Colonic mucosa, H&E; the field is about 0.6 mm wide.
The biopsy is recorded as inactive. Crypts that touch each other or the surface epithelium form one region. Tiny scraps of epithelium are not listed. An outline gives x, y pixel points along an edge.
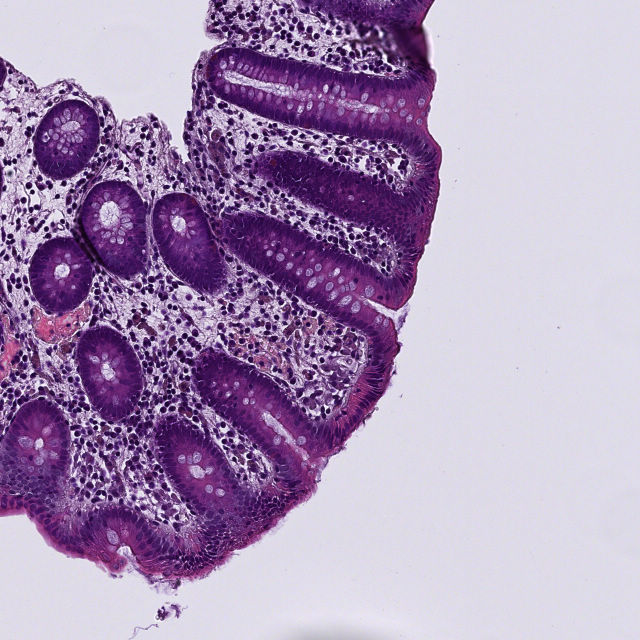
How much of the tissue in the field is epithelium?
About 50%.
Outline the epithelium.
435,0 301,0 363,34 385,32 405,61 396,77 338,71 243,47 223,48 206,64 206,80 224,101 288,126 389,142 411,158 412,172 399,190 295,151 265,153 254,164 256,173 304,204 382,230 396,257 388,272 269,216 243,212 221,221 223,241 241,261 365,337 365,363 345,404 326,419 309,417 254,368 220,352 204,354 193,370 196,390 267,458 272,479 262,486 244,484 210,436 165,417 154,431 155,450 169,481 197,514 195,528 177,534 123,506 74,510 67,497 72,461 67,421 57,406 35,399 16,415 0,446 0,517 26,516 59,551 110,570 127,565 129,550 146,572 181,581 222,565 312,494 326,461 391,385 399,335 379,308 394,311 410,299 430,238 443,159 428,124 437,73 424,21
77,99 62,101 51,109 40,122 33,140 33,152 39,168 45,175 58,181 78,174 87,165 100,141 99,117 86,103
127,182 105,181 82,202 76,227 85,246 69,237 57,237 36,251 29,268 30,284 36,299 48,311 68,313 81,304 94,277 93,257 112,274 124,279 134,277 145,268 149,245 147,209
164,196 155,204 152,229 165,263 195,290 217,294 227,282 228,269 207,216 191,196
100,326 89,330 79,341 76,362 95,410 103,418 117,421 138,405 144,378 127,340